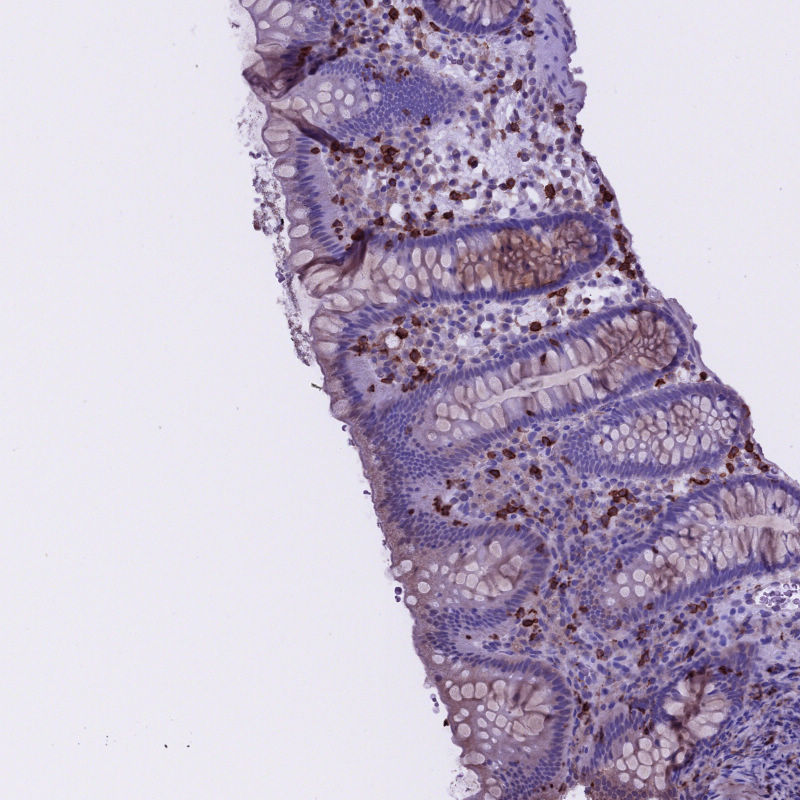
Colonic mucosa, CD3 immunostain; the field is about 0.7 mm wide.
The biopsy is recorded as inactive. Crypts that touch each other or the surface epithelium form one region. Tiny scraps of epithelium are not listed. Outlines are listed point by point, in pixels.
Epithelium:
238,0 255,31 243,75 266,109 262,139 285,198 283,265 314,300 310,344 331,413 358,448 413,620 413,645 476,776 477,791 465,799 555,799 573,708 563,676 541,661 476,646 519,618 545,580 550,551 524,524 454,519 444,500 455,478 497,442 672,372 688,350 687,326 653,302 621,305 482,365 437,371 399,392 381,389 367,360 376,331 426,304 506,303 563,287 605,259 613,235 586,212 470,223 433,237 365,229 344,238 320,147 385,127 438,125 467,106 469,89 424,67 377,69 313,54 341,0
421,0 427,14 436,22 465,36 487,35 506,29 519,15 524,0
750,411 737,391 720,383 656,389 578,429 559,453 582,476 679,477 720,462 747,434
799,488 737,475 680,496 641,542 589,575 579,616 615,635 712,589 798,569
749,652 704,656 653,697 603,717 581,769 589,798 673,799 682,775 740,714 755,669
Epithelium makes up about 55% of the tissue, in 5 regions, 4 cut by the border.